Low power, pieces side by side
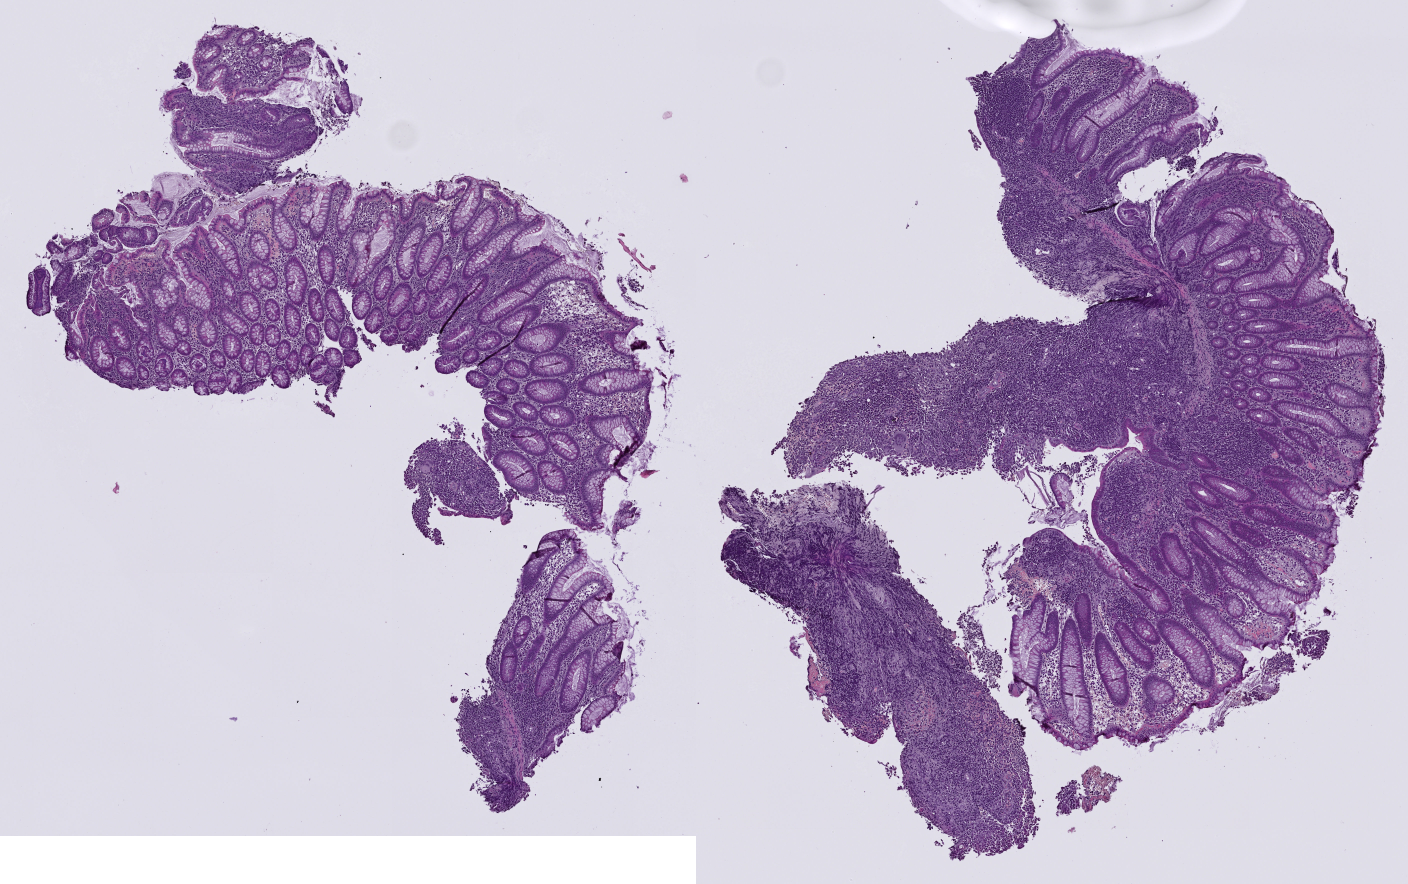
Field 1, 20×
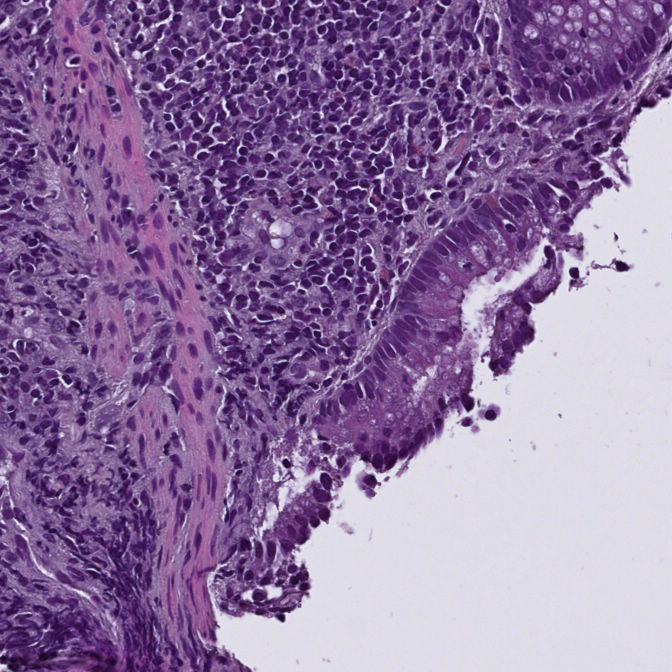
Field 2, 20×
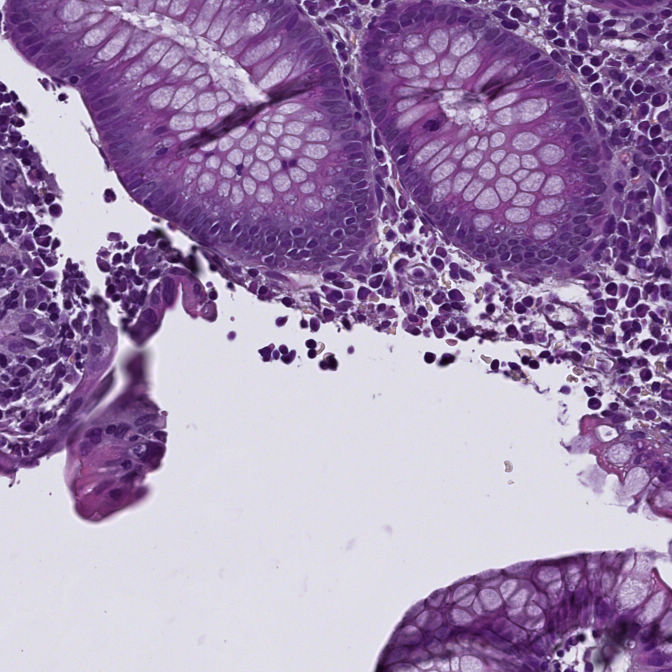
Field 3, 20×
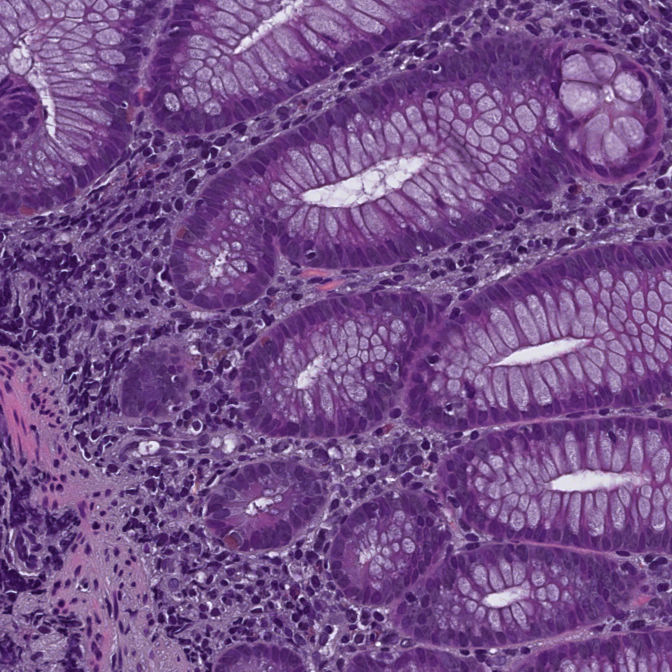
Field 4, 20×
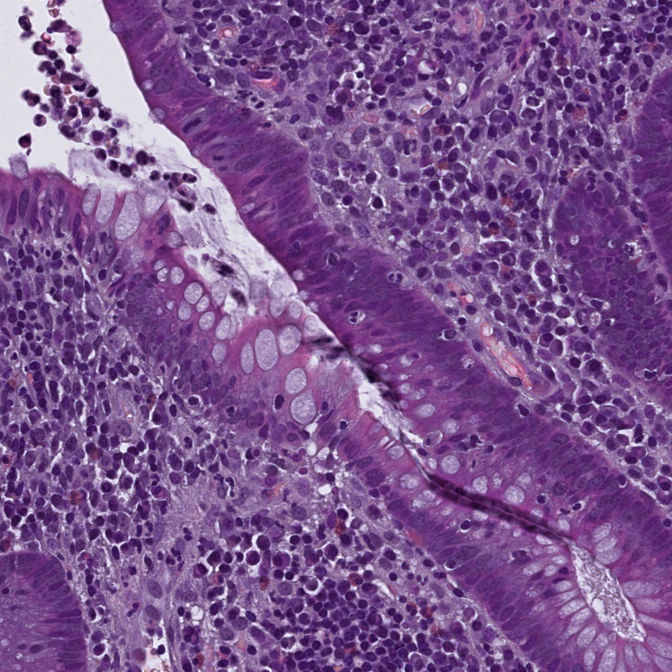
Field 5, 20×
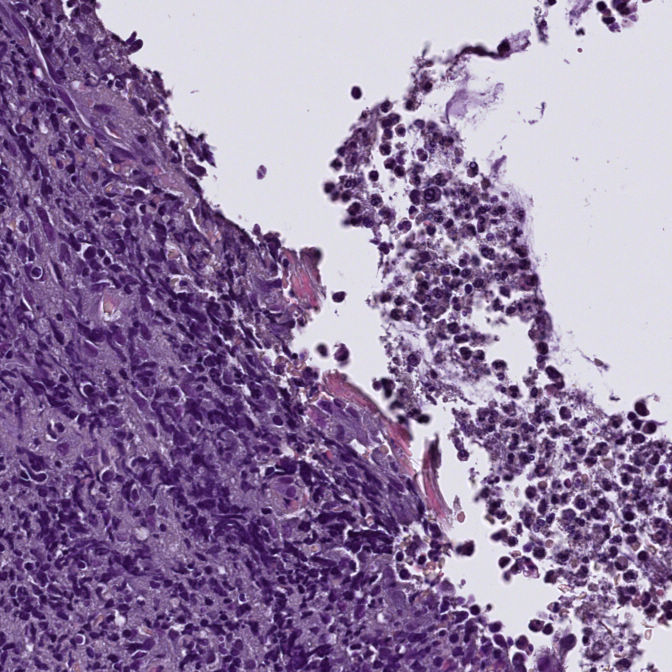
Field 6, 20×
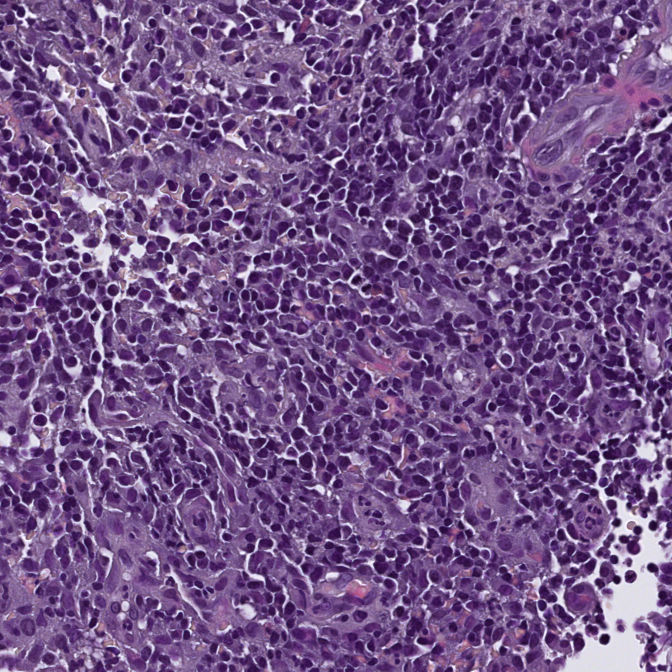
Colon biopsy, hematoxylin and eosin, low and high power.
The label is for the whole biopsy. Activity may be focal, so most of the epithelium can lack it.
Inflammatory bowel disease, active.